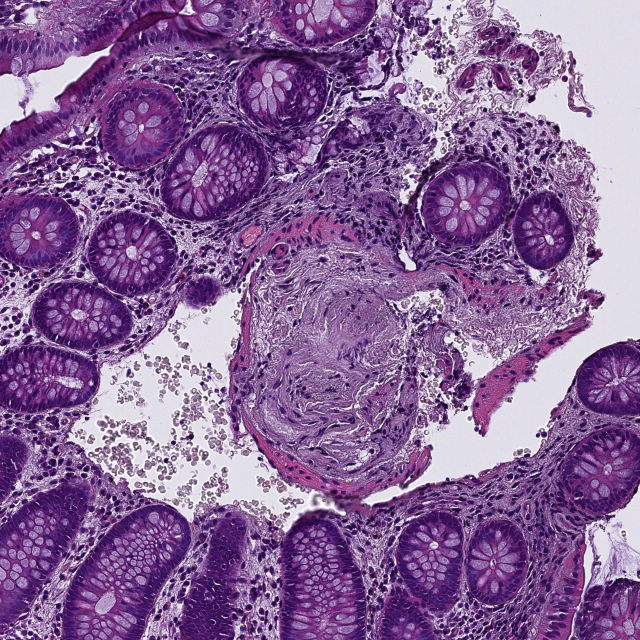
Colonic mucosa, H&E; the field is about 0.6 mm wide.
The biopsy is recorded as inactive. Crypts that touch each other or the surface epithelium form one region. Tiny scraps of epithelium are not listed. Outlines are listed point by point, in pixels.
Epithelium makes up about 40% of the tissue, in 20 regions, 14 cut by the border.
Epithelium:
254,0 63,0 63,15 47,25 1,29 0,76 26,76 59,67 70,57 106,49 108,53 55,99 53,109 34,112 2,132 0,181 25,153 46,145 91,112 101,118 103,144 118,164 139,169 158,161 177,143 183,109 173,95 151,82 116,79 149,55 228,40 241,28
388,117 384,111 356,108 342,121 321,122 300,136 273,135 268,140 271,160 260,142 241,128 206,127 169,164 161,197 177,218 198,223 219,219 256,198 269,173 289,176 350,153 371,141
269,49 250,62 238,79 239,103 248,118 259,125 306,126 325,109 329,94 327,78 298,52
262,7 284,37 306,47 321,47 359,33 378,4 377,0 263,0
428,0 387,0 391,16 376,25 370,44 378,55 380,69 386,80 397,78 405,72 403,41 412,35 418,23 417,18 412,15 412,9
0,202 1,257 36,270 55,266 74,254 81,228 65,202 47,195 13,196
122,211 107,218 93,233 87,249 89,266 114,291 130,297 147,295 168,280 178,252 157,221 133,211
484,164 466,164 444,172 424,195 422,212 428,227 450,245 466,248 485,241 500,227 510,208 512,192 507,180
538,193 521,206 513,225 516,248 524,261 535,269 545,270 569,256 575,244 575,229 567,210 556,196
0,359 0,405 17,413 77,407 88,402 101,383 94,362 50,346 25,344
32,308 34,324 41,334 81,351 116,346 133,325 127,307 93,283 55,284 37,298
607,346 588,358 578,370 577,395 583,405 595,413 618,418 637,416 639,351 626,343
84,482 68,479 40,494 0,529 0,634 31,607 75,540 92,500
12,435 0,435 0,504 13,489 30,454 26,444
186,518 169,505 149,505 107,533 68,587 61,639 141,639 191,546
308,513 281,545 279,638 367,639 367,591 352,550 321,511
522,532 496,519 467,542 461,522 450,513 436,510 414,520 396,550 397,567 408,590 398,587 388,597 378,639 437,639 420,607 437,614 448,611 458,599 463,575 481,603 493,606 510,600 522,587 529,565
630,430 611,427 578,443 563,462 558,483 582,510 607,514 633,497 639,485 639,436
240,512 228,513 211,537 210,551 200,574 192,581 183,606 180,639 235,637 238,571 246,553 249,531 247,520
579,547 565,560 531,639 568,639 574,624 578,639 639,639 639,581 620,578 605,588 596,586 577,612 586,579 585,554